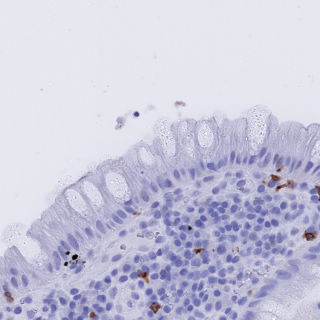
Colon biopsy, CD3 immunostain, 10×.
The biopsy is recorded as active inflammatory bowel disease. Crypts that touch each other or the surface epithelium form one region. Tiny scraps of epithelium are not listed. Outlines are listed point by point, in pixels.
Epithelium makes up about 45% of the tissue, in 2 regions, 2 cut by the border.
Epithelium:
319,123 280,122 271,112 186,117 66,186 25,235 37,244 37,254 28,259 13,244 0,257 0,307 48,285 160,196 204,177 244,169 319,188
319,241 289,259 269,277 239,319 287,319 301,308 308,294 319,285